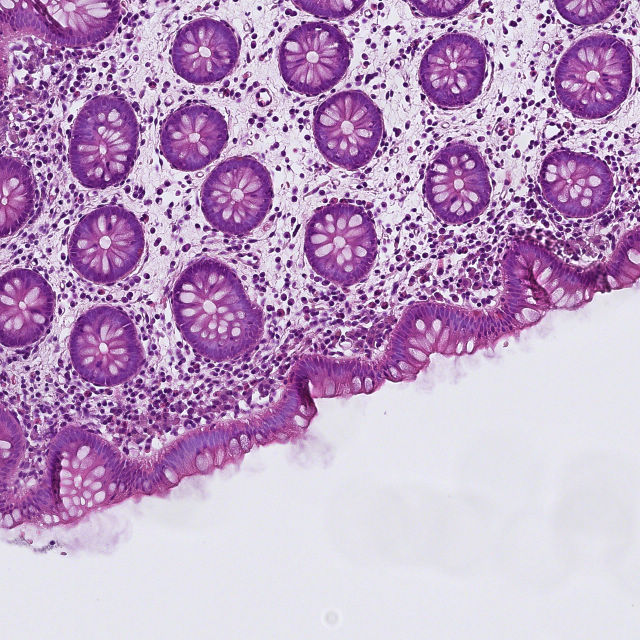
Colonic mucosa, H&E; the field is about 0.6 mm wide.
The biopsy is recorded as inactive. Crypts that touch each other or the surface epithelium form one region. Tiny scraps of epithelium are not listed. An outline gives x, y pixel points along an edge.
Epithelium:
(0, 96) (16, 39) (35, 36) (63, 47) (91, 46) (116, 28) (121, 0) (0, 0)
(119, 96) (103, 95) (90, 101) (72, 128) (69, 166) (80, 183) (90, 189) (102, 190) (124, 180) (139, 153) (139, 124) (130, 105)
(208, 105) (181, 106) (168, 117) (161, 132) (161, 149) (175, 169) (197, 171) (217, 159) (225, 148) (229, 127) (224, 117)
(210, 17) (197, 19) (185, 26) (176, 35) (171, 48) (171, 61) (178, 75) (200, 86) (218, 82) (230, 75) (237, 66) (241, 52) (230, 26)
(323, 22) (296, 26) (278, 48) (277, 61) (284, 81) (310, 97) (336, 85) (351, 62) (351, 47) (345, 36)
(292, 0) (305, 12) (335, 20) (356, 13) (367, 0)
(358, 90) (332, 96) (316, 110) (313, 120) (313, 136) (322, 155) (331, 163) (349, 170) (371, 160) (385, 127) (381, 111)
(408, 0) (424, 16) (437, 20) (458, 15) (474, 0)
(463, 33) (443, 35) (430, 46) (420, 62) (419, 82) (427, 96) (438, 106) (463, 106) (481, 93) (487, 74) (488, 54) (477, 39)
(553, 1) (557, 10) (566, 20) (581, 27) (588, 27) (605, 21) (619, 6) (621, 0)
(612, 35) (594, 34) (580, 40) (559, 62) (554, 75) (557, 96) (576, 116) (588, 120) (605, 117) (618, 109) (630, 93) (633, 57) (628, 47)
(639, 227) (621, 239) (608, 261) (590, 267) (568, 264) (531, 238) (519, 239) (504, 257) (503, 292) (493, 307) (416, 304) (403, 314) (381, 356) (305, 356) (271, 407) (184, 434) (150, 457) (125, 457) (97, 434) (70, 426) (52, 443) (45, 476) (34, 487) (18, 490) (13, 479) (25, 450) (24, 435) (0, 404) (0, 528) (71, 527) (123, 501) (165, 497) (185, 479) (237, 464) (254, 449) (300, 438) (317, 415) (316, 400) (369, 395) (386, 381) (411, 381) (432, 354) (466, 357) (494, 350) (500, 340) (518, 336) (549, 311) (572, 311) (598, 292) (629, 288) (639, 279)
(9, 156) (0, 156) (0, 239) (21, 229) (36, 203) (37, 187) (31, 171)
(122, 207) (102, 206) (86, 215) (70, 237) (68, 257) (73, 267) (99, 284) (114, 282) (132, 271) (145, 245) (139, 221)
(250, 156) (222, 162) (202, 186) (201, 208) (206, 219) (227, 234) (246, 235) (264, 220) (272, 205) (270, 174)
(333, 203) (316, 211) (306, 225) (304, 251) (315, 272) (347, 287) (371, 271) (379, 240) (374, 221) (362, 208)
(466, 142) (443, 149) (429, 166) (423, 185) (431, 208) (454, 225) (480, 215) (491, 200) (488, 166) (479, 151)
(552, 152) (542, 163) (538, 176) (546, 200) (570, 218) (587, 218) (602, 211) (614, 191) (608, 165) (591, 154) (568, 149)
(34, 270) (17, 268) (0, 279) (0, 342) (11, 348) (36, 342) (49, 329) (55, 314) (56, 296)
(102, 305) (78, 319) (69, 338) (69, 354) (83, 379) (112, 387) (139, 371) (145, 353) (129, 316) (119, 308)
(193, 262) (174, 286) (174, 321) (182, 337) (203, 356) (214, 361) (236, 358) (260, 338) (265, 325) (263, 313) (231, 268) (216, 259)
Epithelium makes up about 45% of the tissue, in 21 regions, 7 cut by the border.